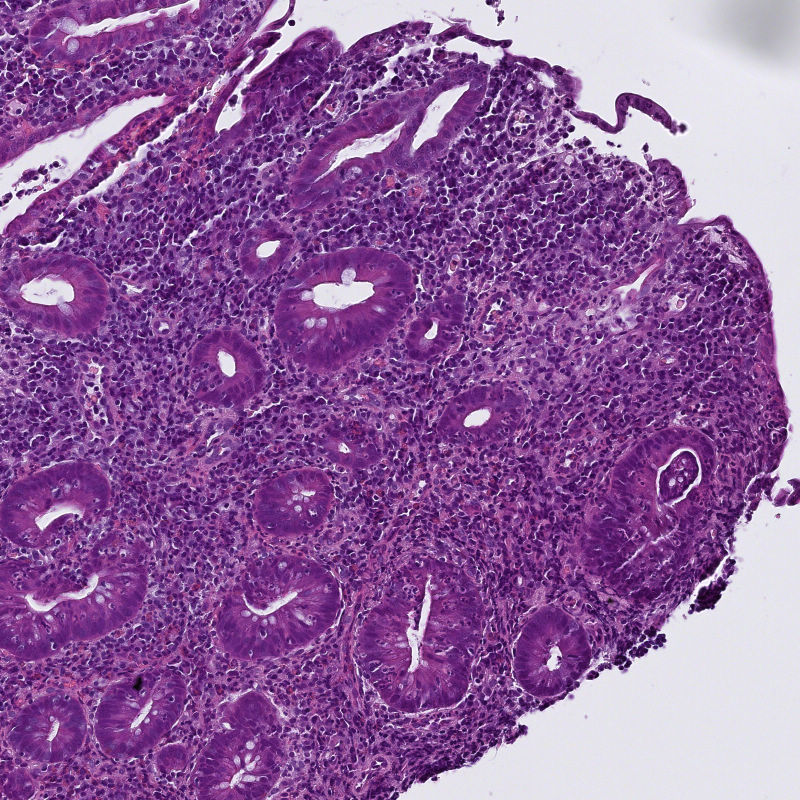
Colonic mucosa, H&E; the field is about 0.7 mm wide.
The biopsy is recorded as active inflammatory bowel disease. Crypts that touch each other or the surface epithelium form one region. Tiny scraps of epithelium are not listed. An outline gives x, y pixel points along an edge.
Epithelium:
190,85 185,81 176,79 148,89 132,88 124,90 106,98 86,112 62,118 40,129 24,129 14,134 1,134 0,168 17,159 46,139 87,127 113,107 118,107 133,100 139,100 146,97 155,98 166,96 170,99 168,103 162,106 153,107 135,116 118,133 95,149 82,166 69,179 49,192 41,195 24,214 19,215 0,234 0,251 6,240 17,235 33,222 46,216 54,209 57,203 81,189 96,174 101,165 117,153 119,146 135,128 141,126 146,121 162,117 184,103 193,94
31,44 49,62 69,66 101,52 191,31 211,19 220,4 218,0 80,0 44,16 33,27; excluding 150,13 149,17 139,22 119,24 110,30 104,28 99,31 96,31 92,34 85,34 84,35 80,35 76,33 76,31 82,26 86,27 93,24 97,24 106,19 113,19 114,20 118,19 120,20 137,13 144,13 145,12 149,12
296,0 289,0 287,12 262,27 262,13 238,36 223,62 223,69 232,77 202,122 201,137 205,143 227,146 246,135 266,113 297,104 321,82 328,66 340,54 341,43 330,31 319,28 303,34 241,92 245,112 242,119 230,129 216,131 218,118 243,76 253,71 280,39 279,30 293,13
490,66 466,65 430,88 392,96 328,133 294,174 294,203 314,210 349,196 383,170 414,175 427,169 472,120 486,94; excluding 390,141 389,144 384,149 380,151 375,151 372,153 369,153 363,157 356,156 347,158 336,167 332,166 335,162 339,152 341,150 353,145 356,145 358,147 360,147 362,145 362,141 363,140 367,140 368,139 375,139 376,140 380,139 382,141 386,140; excluding 467,86 468,88 443,117 438,126 436,135 428,138 418,148 414,149 414,139 420,127 427,118 428,109 433,102 444,92
432,24 424,21 404,21 381,31 364,36 355,44 347,49 347,52 351,56 360,54 369,48 395,39 413,35 428,35 431,31
437,35 438,44 448,42 458,37 465,37 484,47 500,47 503,50 503,61 514,61 527,66 534,71 544,73 551,78 556,85 554,90 564,101 564,108 576,119 595,125 602,131 611,134 620,132 624,128 631,114 629,111 630,108 647,115 669,130 675,126 672,118 662,106 647,97 631,92 622,93 617,97 615,102 616,122 613,125 591,112 582,110 578,104 580,92 583,86 582,81 579,78 569,75 566,70 559,65 552,66 538,58 531,59 526,56 510,53 508,49 511,46 512,41 509,39 496,40 472,33 464,24 461,25 458,23
0,277 0,298 14,315 71,337 94,328 108,303 107,287 96,269 71,255 45,254 18,262; excluding 23,286 30,282 40,282 43,279 61,281 72,287 73,298 70,301 60,298 55,304 33,302 25,298
274,221 262,221 246,234 240,262 252,277 261,278 270,274 291,253 291,236
400,259 375,249 350,249 303,264 284,289 275,317 290,355 312,369 332,372 381,344 413,296 412,275; excluding 372,288 371,295 364,301 344,308 327,308 315,301 314,288 322,284 340,285 350,280 369,283
649,160 647,166 652,190 659,196 667,209 665,217 666,226 657,251 636,270 600,290 591,303 596,310 601,311 608,306 624,305 641,300 648,294 656,272 678,250 683,238 704,228 724,228 724,235 731,240 746,263 752,285 757,294 756,318 761,357 761,375 765,381 766,390 763,394 765,462 748,493 750,507 756,510 763,496 770,495 778,481 776,477 772,476 772,473 778,468 789,439 788,424 790,417 785,395 779,381 775,357 772,295 764,268 746,238 734,229 733,223 727,217 720,215 709,220 695,217 683,223 681,219 692,208 692,200 682,172 665,158
216,330 193,351 191,378 203,402 237,408 262,390 265,367 257,351 237,333
460,295 438,299 410,326 406,352 411,359 428,361 458,339 465,314 465,302
104,475 90,463 78,461 21,480 0,508 2,530 17,545 37,548 48,544 68,524 94,520 108,507 111,496
322,472 299,469 267,482 256,498 255,516 260,525 271,534 289,538 308,534 322,524 334,497 333,487
322,431 319,442 324,452 342,466 358,470 372,465 379,458 379,439 373,430 351,421 336,421
522,396 503,385 475,387 447,406 438,433 455,446 477,448 503,441 521,427
692,428 661,430 636,445 581,535 585,568 627,600 655,599 693,560 702,488 717,459
797,479 790,479 788,482 793,488 792,491 782,489 774,499 774,504 777,507 794,506 799,503 799,481
144,545 99,542 80,566 70,568 32,557 2,564 0,648 35,661 128,622 148,588
337,581 317,563 295,555 258,560 222,602 216,620 219,641 243,660 273,658 308,645 336,619 341,604
412,559 392,577 356,646 363,673 384,701 408,713 449,707 464,696 483,626 476,584 454,564; excluding 428,596 430,599 429,611 422,635 417,639 418,663 416,667 411,671 410,667 413,661 413,649 408,637 407,630 410,628 414,631 419,630 425,597
559,609 543,608 532,616 516,648 517,679 539,697 568,690 582,677 592,657 583,627
63,691 40,697 13,721 8,739 15,749 42,763 61,761 77,752 87,731 87,720 79,701
177,671 148,670 110,688 99,706 96,736 107,754 119,759 140,755 155,746 174,725 187,693
182,746 178,744 171,745 159,754 157,764 161,770 165,772 177,772 186,767 189,761 189,756
263,695 247,694 225,711 219,732 193,773 199,799 264,799 276,783 283,749 277,712
4,782 3,790 11,799 31,799 38,792 38,788 33,779 24,770 15,771
Epithelium makes up about 30% of the tissue, in 27 regions, 9 cut by the border.